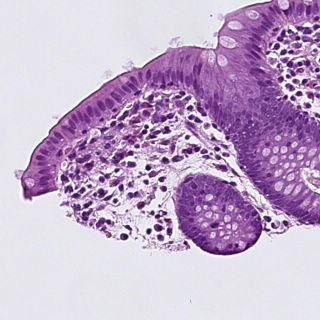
Colon biopsy, H&E, 10×.
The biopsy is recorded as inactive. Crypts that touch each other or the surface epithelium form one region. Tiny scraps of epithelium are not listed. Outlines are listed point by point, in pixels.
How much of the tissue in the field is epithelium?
About 55%.
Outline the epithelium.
319,0 241,7 225,16 215,47 171,48 108,81 62,117 34,150 22,174 23,194 31,199 53,192 73,142 142,92 187,90 232,142 256,189 290,216 319,226 319,122 285,97 268,63 268,46 283,27 319,21
187,177 176,189 174,204 179,227 188,239 213,255 239,254 258,241 262,220 237,189 204,173